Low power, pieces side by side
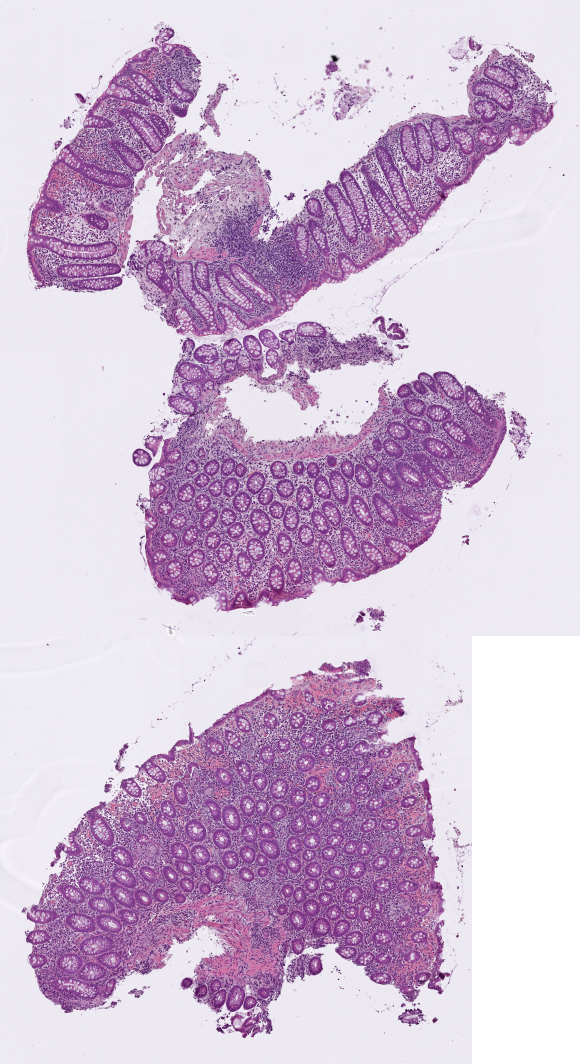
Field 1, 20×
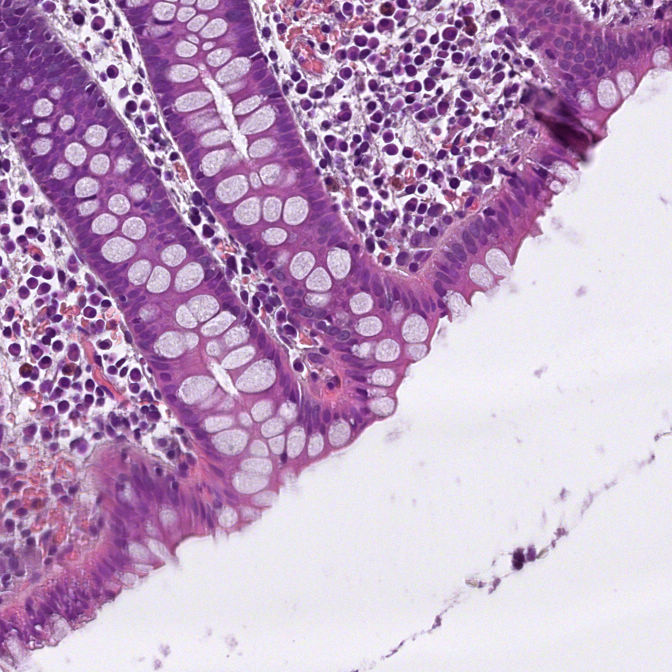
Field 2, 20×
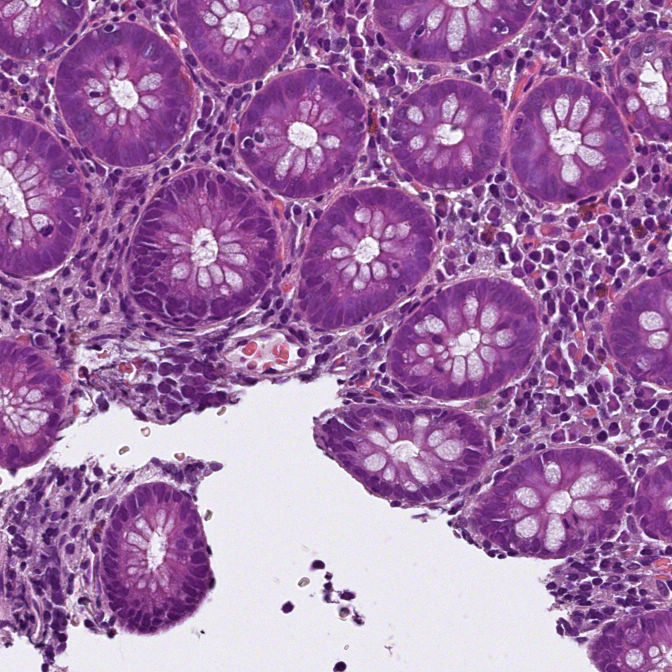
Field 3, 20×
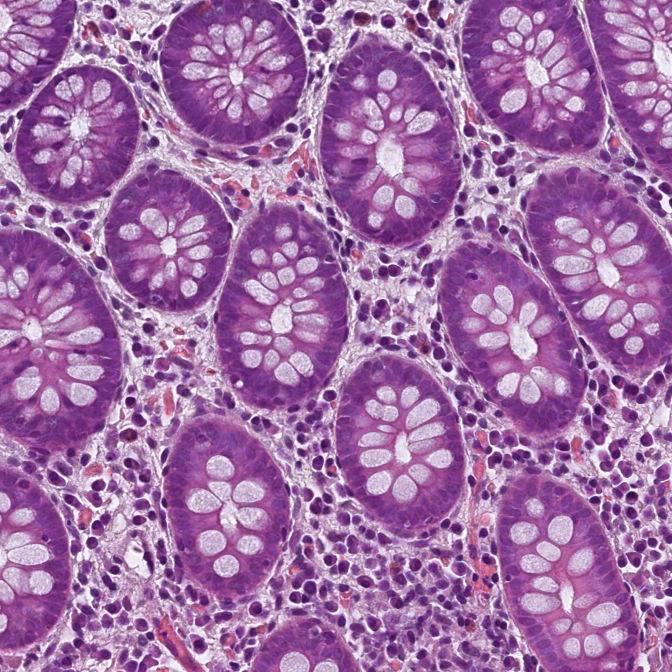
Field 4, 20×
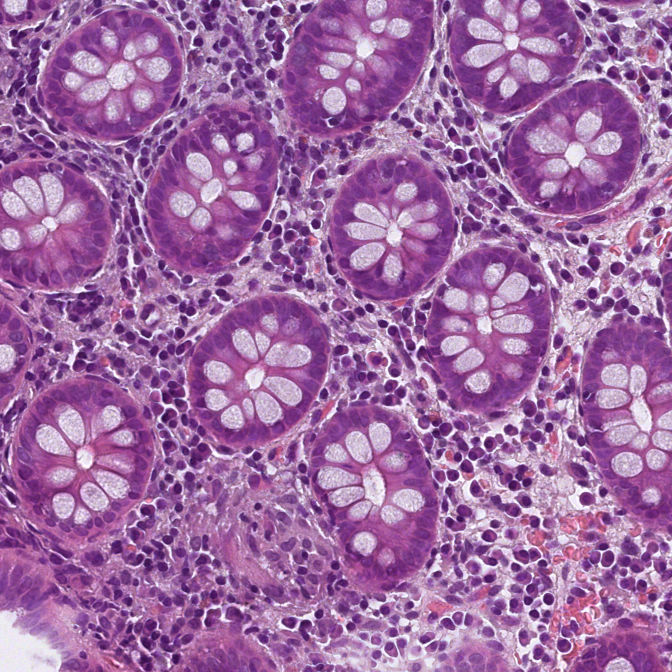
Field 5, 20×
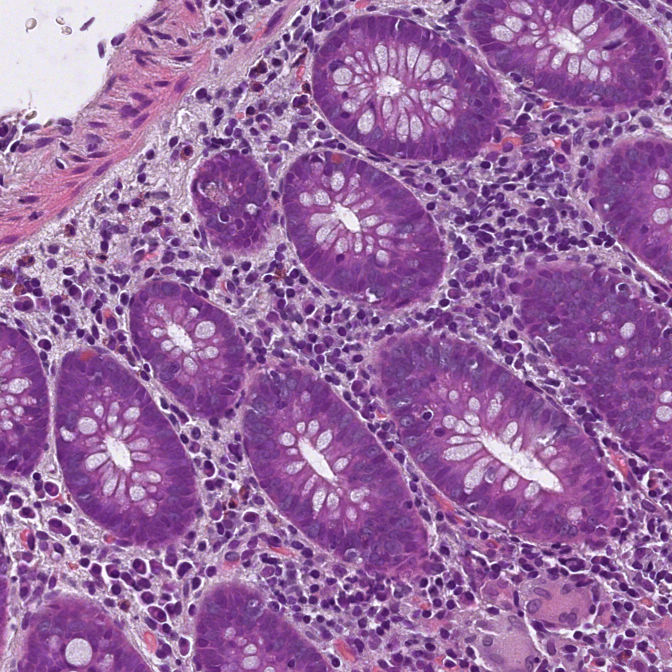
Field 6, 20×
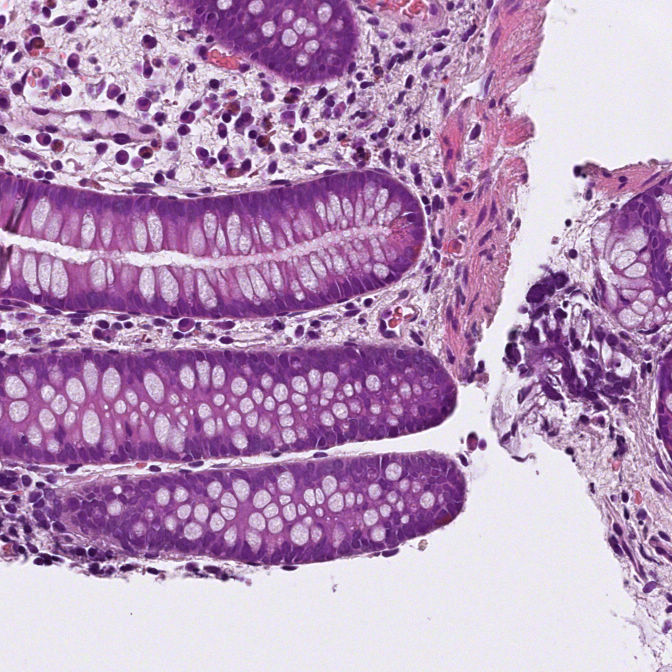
Colon biopsy, hematoxylin and eosin, low and high power.
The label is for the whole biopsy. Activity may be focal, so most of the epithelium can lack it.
No active colitis: no neutrophils within the epithelium.